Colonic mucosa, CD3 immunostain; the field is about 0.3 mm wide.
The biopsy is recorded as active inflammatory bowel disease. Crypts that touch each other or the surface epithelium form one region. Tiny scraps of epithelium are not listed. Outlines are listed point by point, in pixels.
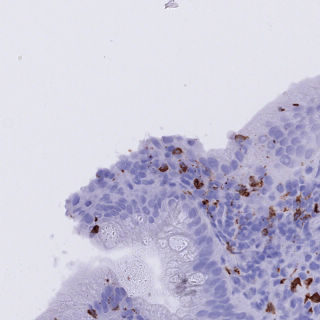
Epithelium:
319,74 289,85 223,148 206,151 192,138 147,134 64,200 65,215 97,247 154,252 173,307 151,300 145,265 133,258 124,272 76,273 35,319 258,319 233,293 188,188 239,174 258,159 277,170 311,160 319,151
Epithelium makes up about 60% of the tissue, in 1 region, 1 cut by the border.